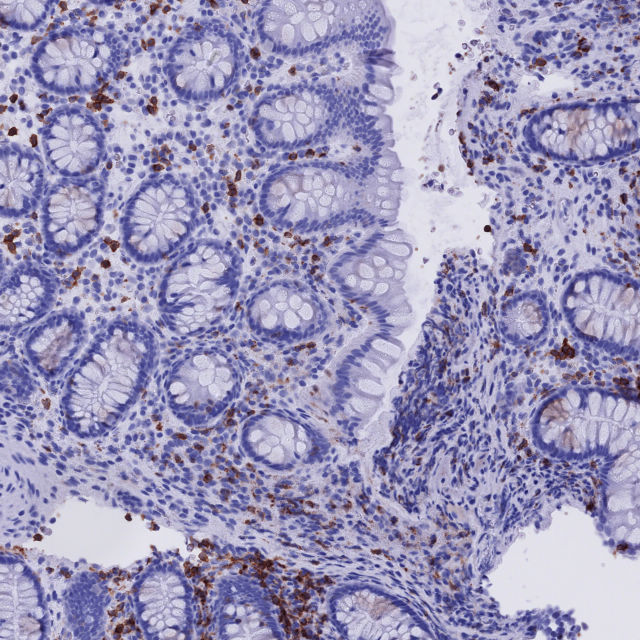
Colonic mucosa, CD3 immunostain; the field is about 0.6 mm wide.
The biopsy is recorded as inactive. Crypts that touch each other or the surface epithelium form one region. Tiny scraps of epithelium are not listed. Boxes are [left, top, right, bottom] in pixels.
Epithelium:
[0, 106, 106, 257]
[0, 0, 55, 31]
[31, 25, 130, 95]
[164, 19, 243, 103]
[249, 0, 414, 448]
[524, 98, 639, 165]
[0, 249, 158, 439]
[120, 174, 242, 337]
[0, 362, 34, 401]
[164, 346, 241, 426]
[245, 279, 331, 343]
[499, 290, 550, 347]
[560, 268, 639, 364]
[240, 410, 331, 472]
[530, 385, 639, 555]
[0, 555, 50, 639]
[65, 572, 109, 639]
[131, 562, 194, 639]
[215, 576, 285, 639]
[327, 582, 440, 639]
Epithelium makes up about 40% of the tissue, in 20 regions, 13 cut by the border.